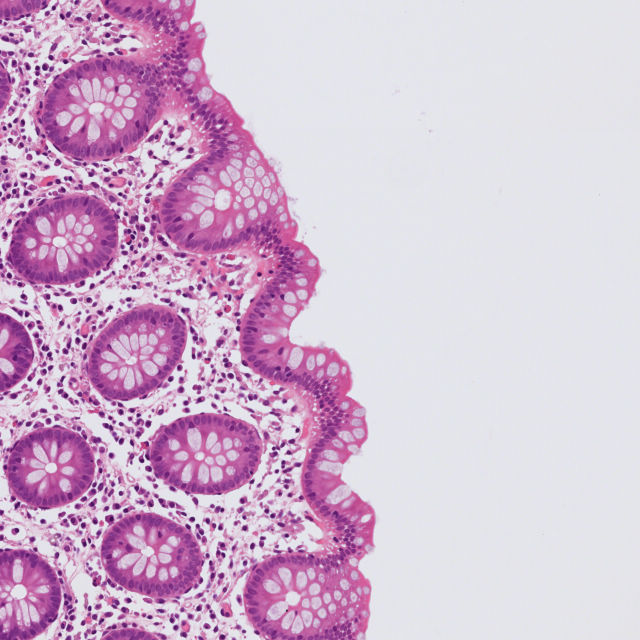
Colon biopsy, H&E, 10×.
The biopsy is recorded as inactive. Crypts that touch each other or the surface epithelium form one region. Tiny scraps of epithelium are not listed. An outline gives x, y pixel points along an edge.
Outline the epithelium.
0,64 0,117 12,95 10,76
0,19 11,20 37,12 52,0 0,0
101,0 149,46 137,57 72,66 45,94 39,121 59,151 84,161 133,151 166,114 190,127 200,157 159,201 161,226 185,250 242,251 265,270 243,319 240,349 255,373 288,387 310,418 301,485 319,518 322,548 257,566 244,589 247,618 267,639 366,639 371,587 359,563 373,543 376,517 355,492 344,492 339,471 368,438 366,416 348,394 350,370 338,354 299,345 289,335 313,295 319,260 297,239 275,170 211,84 203,57 206,32 192,20 197,0
104,202 87,195 46,201 15,228 7,260 36,284 63,286 93,276 115,259 119,225
0,313 0,393 15,386 25,377 35,354 30,336 24,327 11,316
179,315 160,305 144,305 114,320 89,351 86,373 105,398 119,401 158,388 180,362 187,343
61,427 39,429 12,448 5,470 12,491 44,510 77,499 91,485 96,470 85,439
163,426 152,443 150,461 156,475 181,491 225,494 244,485 257,471 261,439 245,421 200,413
28,550 0,554 0,639 33,639 57,618 60,581 44,559
105,535 101,546 105,568 113,580 130,591 154,598 175,597 188,592 202,571 203,555 192,534 163,516 129,515
103,639 158,639 149,632 136,628 116,630
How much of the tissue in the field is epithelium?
About 50%.